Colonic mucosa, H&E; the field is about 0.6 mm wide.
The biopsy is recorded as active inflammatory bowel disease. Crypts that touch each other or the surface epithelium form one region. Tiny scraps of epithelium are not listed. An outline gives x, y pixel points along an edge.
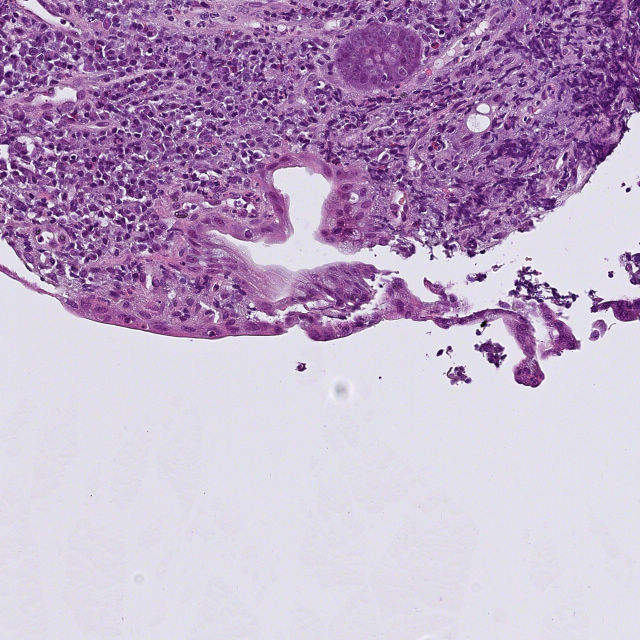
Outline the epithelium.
418,36 403,27 383,24 354,31 335,55 339,74 347,85 361,92 385,90 405,82 422,60 423,46
60,299 66,309 80,317 169,337 271,337 297,326 311,338 325,342 360,332 392,318 434,321 444,329 468,325 482,319 501,319 513,333 525,356 515,371 516,379 521,384 539,385 544,378 534,359 538,353 548,357 564,350 573,351 580,342 546,303 521,303 517,311 483,309 466,316 457,316 461,303 449,290 425,277 423,285 440,300 424,301 409,292 405,281 398,277 385,285 380,303 368,313 362,306 371,297 368,282 375,272 371,265 337,262 308,272 297,272 254,262 239,246 228,242 226,236 244,242 269,244 282,242 288,237 289,209 286,200 272,184 274,173 287,168 303,168 307,173 319,174 332,186 325,202 321,224 315,232 318,240 344,253 370,250 376,246 390,247 394,243 390,234 375,232 375,189 371,179 355,167 339,168 308,151 274,159 259,169 260,186 272,207 272,213 266,221 238,222 211,213 197,219 186,230 185,242 181,247 181,254 188,264 200,266 203,271 221,269 236,279 267,317 266,320 224,319 212,321 207,326 187,320 183,324 175,324 149,308 133,313 132,303 107,303 93,295 64,296
591,306 591,310 593,312 611,309 616,318 624,322 630,322 639,317 638,299 634,301 623,299 600,300
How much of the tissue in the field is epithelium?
About 20%.